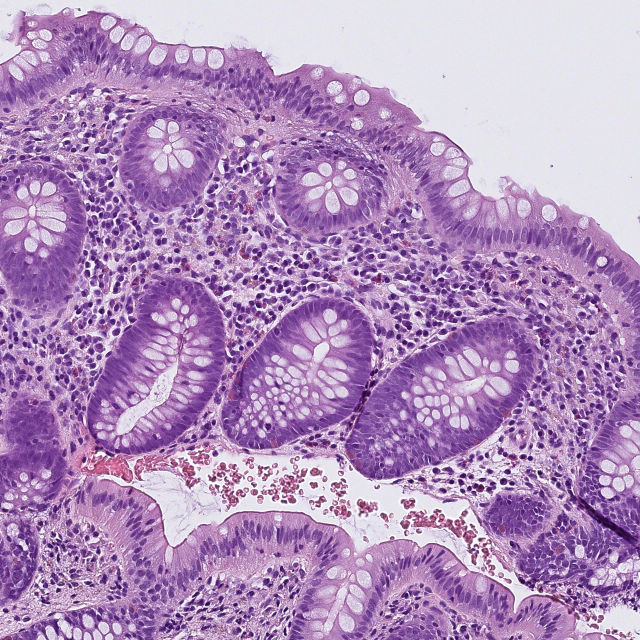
Colonic mucosa, H&E; the field is about 0.6 mm wide.
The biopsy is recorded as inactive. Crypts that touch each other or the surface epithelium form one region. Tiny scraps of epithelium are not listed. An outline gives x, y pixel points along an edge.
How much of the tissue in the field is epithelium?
About 55%.
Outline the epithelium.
19,22 20,51 0,63 0,114 60,94 80,77 132,91 180,91 199,102 271,111 317,131 311,145 282,158 276,178 278,211 302,232 325,235 365,223 385,212 399,188 412,188 434,230 456,249 539,254 567,264 601,290 622,327 630,378 578,473 576,500 583,522 566,513 553,517 547,500 504,493 483,514 482,523 503,539 534,538 519,558 519,570 529,579 583,585 604,597 636,584 639,265 590,218 524,189 510,188 499,199 481,194 469,178 470,160 455,142 422,128 418,117 387,92 329,67 304,65 275,74 254,49 163,43 139,25 118,16 96,16 95,11 25,16
221,116 191,104 161,105 141,114 123,143 119,173 124,188 140,205 160,213 196,198 226,150 228,125
25,164 0,176 0,269 18,303 42,316 71,296 87,220 75,183 48,165
193,281 161,277 109,357 86,416 101,450 130,458 166,447 197,421 218,387 227,356 223,317; excluding 176,363 177,373 173,379 172,388 165,401 155,406 147,414 142,416 129,431 119,434 117,432 117,428 121,416 128,409 136,406 148,398 158,377 174,363
368,317 334,298 290,312 238,373 221,410 227,438 265,451 348,417 371,373 375,338
530,334 511,317 488,318 404,360 345,443 355,469 376,481 400,478 491,437 535,374
0,638 157,639 164,609 185,599 205,577 288,556 305,558 310,572 287,639 364,639 383,603 409,582 425,582 461,612 482,618 507,635 618,639 580,632 561,605 544,596 529,596 516,605 509,588 470,570 442,545 420,546 399,539 359,551 343,529 302,512 235,513 220,524 203,525 171,545 160,507 153,498 132,486 94,476 86,477 74,490 74,506 106,529 117,543 132,587 129,598 67,611
30,396 11,407 4,425 0,607 17,599 32,582 39,563 39,540 30,517 58,496 68,476 57,419 47,403
448,623 443,613 434,609 420,615 386,639 440,639 446,634